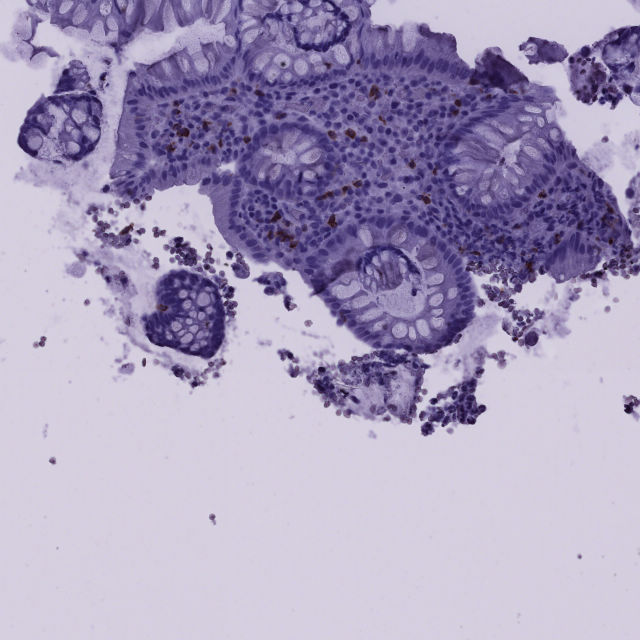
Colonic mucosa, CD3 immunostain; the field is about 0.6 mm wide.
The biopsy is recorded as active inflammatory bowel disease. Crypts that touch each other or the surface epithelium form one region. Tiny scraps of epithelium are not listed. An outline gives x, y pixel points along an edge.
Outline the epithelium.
78,60 71,61 62,70 52,94 41,98 26,113 18,143 26,154 47,164 63,160 78,162 98,146 104,103 91,83 86,66
25,0 33,11 99,48 120,49 147,31 163,36 177,28 201,28 195,38 128,74 109,176 116,194 128,200 197,185 225,241 256,263 272,258 243,218 242,182 286,201 315,199 340,173 333,145 316,127 285,121 253,136 238,174 224,170 216,157 184,154 145,173 152,156 150,118 161,103 225,85 238,74 280,91 307,91 357,70 496,87 504,93 496,106 461,124 439,155 451,198 472,217 502,222 528,206 574,156 555,117 561,99 554,86 531,80 499,46 485,48 471,64 450,32 435,31 426,22 377,24 372,9 378,0
621,28 605,38 601,44 600,56 607,73 619,85 623,96 639,108 639,25
307,257 308,285 379,351 436,353 475,318 477,287 462,259 406,214 361,218
604,246 584,235 573,233 546,255 543,264 546,271 557,279 574,278 598,265 604,254
160,275 153,287 155,307 139,317 143,337 153,346 189,357 213,356 225,337 219,288 187,270
253,280 263,288 263,293 268,297 278,297 288,288 289,282 283,273 278,270 265,270
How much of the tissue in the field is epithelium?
About 50%.